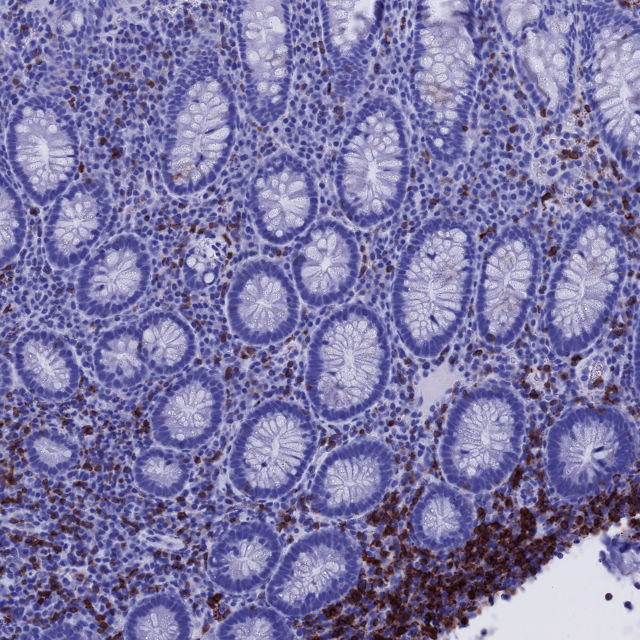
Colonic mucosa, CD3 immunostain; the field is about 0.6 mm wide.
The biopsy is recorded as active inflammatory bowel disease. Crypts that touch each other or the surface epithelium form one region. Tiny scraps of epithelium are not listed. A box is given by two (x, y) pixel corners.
Epithelium:
(7, 95)-(112, 268)
(39, 0)-(142, 40)
(161, 47)-(238, 195)
(234, 0)-(294, 122)
(318, 0)-(387, 101)
(334, 97)-(410, 227)
(408, 0)-(483, 166)
(492, 0)-(639, 177)
(0, 174)-(26, 268)
(77, 237)-(151, 316)
(183, 240)-(226, 291)
(228, 153)-(360, 345)
(392, 217)-(476, 357)
(476, 226)-(541, 345)
(545, 212)-(627, 353)
(14, 331)-(80, 400)
(93, 311)-(196, 390)
(152, 369)-(225, 448)
(306, 305)-(390, 422)
(26, 429)-(79, 475)
(134, 449)-(190, 497)
(230, 400)-(317, 499)
(310, 440)-(395, 519)
(409, 483)-(473, 550)
(440, 385)-(525, 491)
(547, 406)-(636, 498)
(125, 595)-(191, 639)
(209, 524)-(280, 592)
(217, 606)-(289, 639)
(267, 530)-(360, 619)
(598, 535)-(639, 577)
Epithelium makes up about 45% of the tissue, in 31 regions, 9 cut by the border.